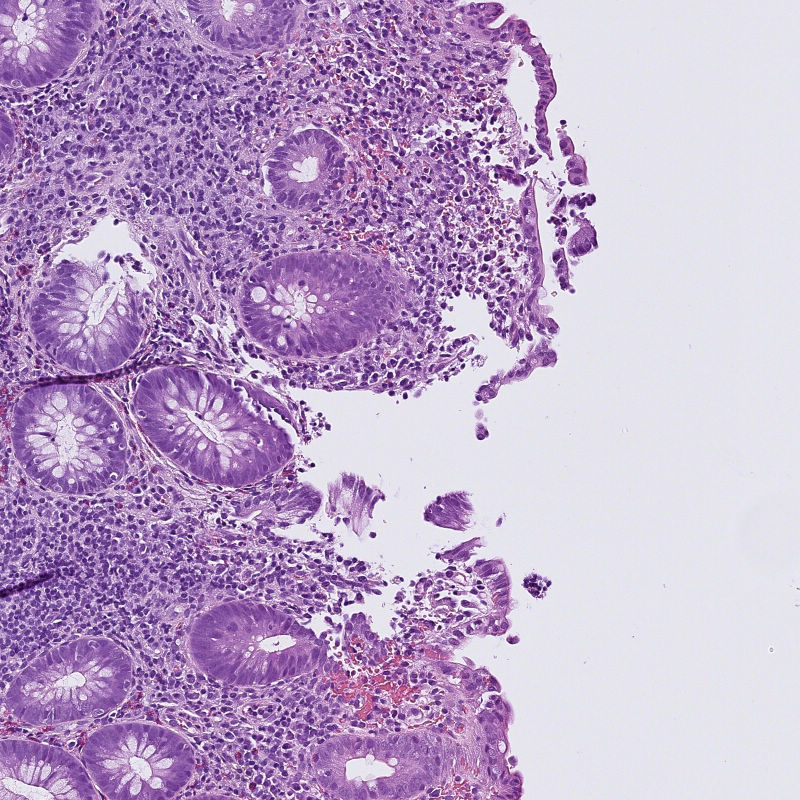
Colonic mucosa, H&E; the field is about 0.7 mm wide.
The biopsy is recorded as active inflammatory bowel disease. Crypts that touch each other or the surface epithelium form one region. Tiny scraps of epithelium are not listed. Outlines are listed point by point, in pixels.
Epithelium makes up about 35% of the tissue, in 23 regions, 7 cut by the border.
Epithelium:
(0, 108) (0, 166) (9, 158) (16, 139) (15, 127)
(0, 81) (29, 89) (67, 69) (97, 23) (97, 0) (0, 0)
(186, 0) (203, 40) (234, 53) (284, 45) (299, 19) (298, 0) (228, 0) (235, 3) (228, 19) (223, 0)
(421, 0) (426, 7) (439, 9) (447, 19) (458, 22) (468, 32) (494, 43) (512, 43) (519, 46) (530, 58) (538, 86) (538, 101) (535, 107) (536, 141) (543, 151) (549, 151) (552, 142) (548, 135) (546, 112) (556, 95) (557, 84) (551, 67) (551, 58) (527, 23) (511, 16) (499, 26) (492, 27) (491, 24) (504, 11) (496, 3) (491, 5) (487, 2) (471, 2) (461, 5) (458, 3) (459, 0)
(393, 267) (342, 251) (278, 258) (245, 282) (240, 315) (250, 335) (280, 356) (343, 353) (371, 339) (397, 310)
(321, 129) (287, 137) (268, 159) (267, 180) (278, 203) (293, 211) (314, 210) (342, 191) (346, 183) (348, 159) (343, 148); excluding (317, 159) (317, 174) (313, 180) (299, 181) (290, 176) (290, 172) (294, 169) (295, 163) (302, 163) (307, 158)
(526, 190) (519, 199) (519, 250) (528, 259) (525, 269) (532, 273) (531, 292) (527, 299) (528, 314) (536, 329) (553, 338) (558, 332) (558, 324) (548, 315) (550, 308) (539, 303) (545, 266) (538, 229) (538, 209) (534, 193)
(591, 193) (563, 195) (555, 203) (552, 215) (547, 221) (548, 224) (554, 225) (554, 235) (560, 246) (552, 254) (551, 259) (556, 266) (555, 275) (562, 290) (572, 288) (567, 254) (577, 258) (598, 247) (597, 232) (584, 211) (596, 201) (596, 197)
(560, 131) (558, 133) (558, 145) (566, 158) (569, 179) (574, 185) (583, 185) (588, 178) (584, 161) (575, 151) (572, 139) (566, 132)
(50, 378) (29, 389) (16, 407) (11, 437) (17, 459) (33, 479) (60, 494) (83, 496) (107, 488) (125, 473) (123, 424) (86, 377); excluding (67, 414) (73, 416) (72, 425) (75, 429) (75, 440) (78, 453) (76, 458) (79, 462) (78, 465) (70, 461) (61, 464) (59, 461) (60, 445) (57, 441) (58, 423) (64, 419)
(63, 261) (29, 309) (32, 333) (49, 356) (73, 370) (93, 374) (113, 369) (139, 344) (141, 304) (127, 289) (98, 324) (88, 324) (89, 305) (82, 298) (88, 292) (88, 272) (77, 261)
(141, 381) (134, 398) (141, 431) (174, 464) (210, 484) (253, 483) (293, 454) (289, 433) (272, 416) (285, 419) (286, 410) (260, 390) (251, 389) (245, 399) (216, 375) (187, 366) (154, 371)
(557, 353) (547, 343) (540, 343) (528, 353) (518, 367) (507, 371) (503, 369) (497, 371) (486, 385) (477, 391) (478, 397) (484, 400) (491, 399) (497, 395) (498, 389) (505, 382) (525, 379) (535, 367) (553, 367) (558, 360)
(323, 500) (319, 492) (311, 486) (303, 483) (290, 483) (274, 493) (240, 504) (234, 511) (237, 516) (245, 517) (262, 510) (263, 512) (255, 519) (258, 526) (284, 529) (294, 524) (302, 524) (314, 517)
(331, 484) (326, 505) (344, 518) (368, 519) (377, 502) (382, 499) (378, 489) (367, 485) (356, 475) (342, 476)
(472, 505) (464, 492) (457, 491) (439, 498) (426, 511) (425, 517) (436, 526) (459, 531) (466, 525)
(132, 661) (104, 638) (83, 638) (44, 653) (15, 679) (6, 695) (6, 705) (15, 717) (34, 726) (71, 723) (109, 711) (126, 697)
(190, 633) (198, 666) (213, 678) (240, 687) (342, 671) (312, 630) (263, 604) (222, 604) (204, 614); excluding (260, 648) (261, 641) (272, 637) (290, 636) (295, 640) (295, 643) (292, 646) (282, 650) (276, 650) (270, 652)
(501, 560) (480, 558) (474, 565) (491, 594) (490, 608) (443, 631) (425, 652) (445, 720) (420, 732) (333, 738) (312, 758) (324, 789) (342, 799) (407, 799) (450, 774) (472, 770) (488, 781) (490, 799) (520, 799) (523, 780) (508, 755) (512, 708) (488, 670) (467, 657) (453, 660) (454, 650) (472, 636) (500, 637) (511, 627) (512, 582); excluding (346, 763) (353, 759) (362, 759) (372, 755) (376, 760) (385, 763) (394, 771) (389, 776) (381, 776) (373, 780) (348, 780)
(346, 614) (343, 617) (345, 624) (342, 646) (345, 662) (351, 667) (372, 669) (389, 659) (389, 640) (381, 639) (371, 629) (364, 613)
(479, 542) (477, 539) (472, 537) (460, 545) (446, 551) (444, 555) (446, 559) (452, 562) (467, 561) (472, 556) (474, 549) (478, 547)
(0, 741) (0, 799) (33, 799) (8, 789) (5, 778) (41, 787) (51, 799) (97, 799) (84, 768) (69, 753) (20, 739)
(86, 741) (83, 761) (110, 799) (170, 799) (195, 766) (194, 752) (181, 736) (150, 724) (116, 724)